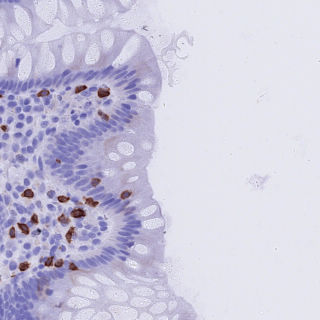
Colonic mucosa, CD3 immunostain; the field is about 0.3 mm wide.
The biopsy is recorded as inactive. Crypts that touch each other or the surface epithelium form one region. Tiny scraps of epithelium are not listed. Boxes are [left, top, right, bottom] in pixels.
Epithelium makes up about 70% of the tissue, in 1 region, 1 cut by the border.
Epithelium:
[0, 0, 198, 319]